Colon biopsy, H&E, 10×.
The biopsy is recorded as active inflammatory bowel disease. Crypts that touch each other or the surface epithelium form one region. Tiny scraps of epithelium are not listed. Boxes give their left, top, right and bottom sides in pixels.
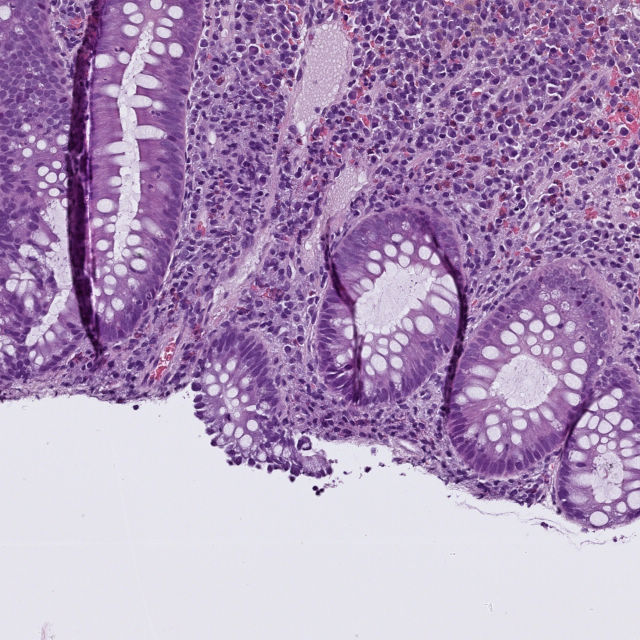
Epithelium makes up about 40% of the tissue, in 4 regions, 2 cut by the border.
Epithelium:
left=0, top=0, right=204, bottom=384
left=315, top=208, right=469, bottom=410
left=191, top=328, right=335, bottom=483
left=441, top=261, right=639, bottom=531